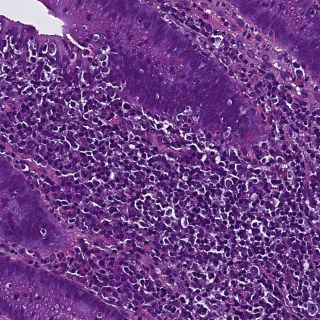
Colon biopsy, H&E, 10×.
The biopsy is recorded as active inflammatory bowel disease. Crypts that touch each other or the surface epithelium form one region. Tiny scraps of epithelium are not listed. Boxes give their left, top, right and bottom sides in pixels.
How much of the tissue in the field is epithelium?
About 30%.
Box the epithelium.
left=0, top=0, right=263, bottom=143
left=225, top=0, right=319, bottom=85
left=0, top=153, right=71, bottom=252
left=0, top=256, right=128, bottom=319